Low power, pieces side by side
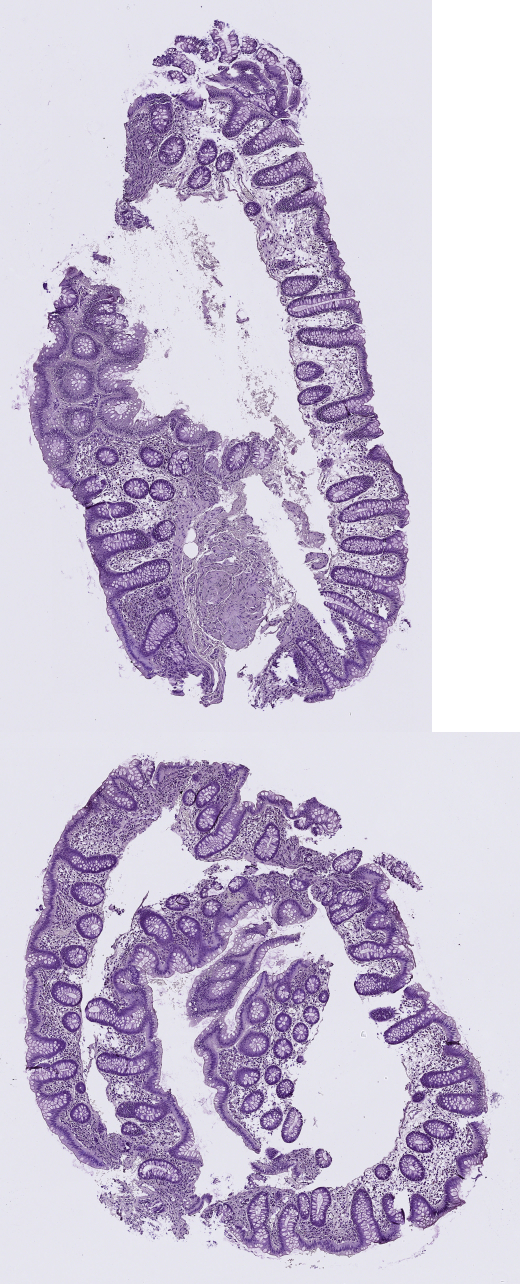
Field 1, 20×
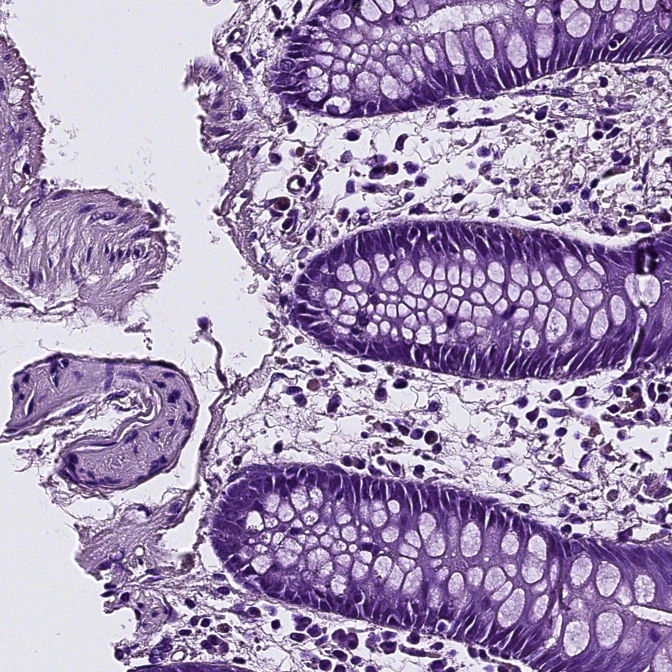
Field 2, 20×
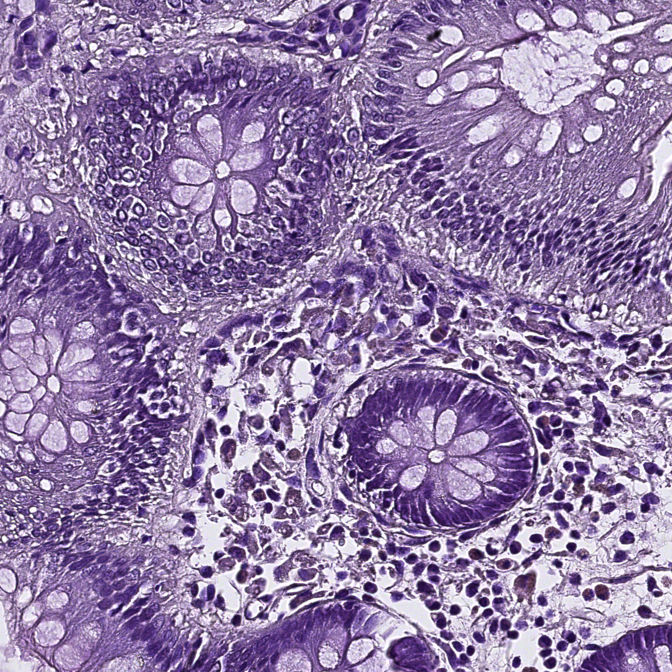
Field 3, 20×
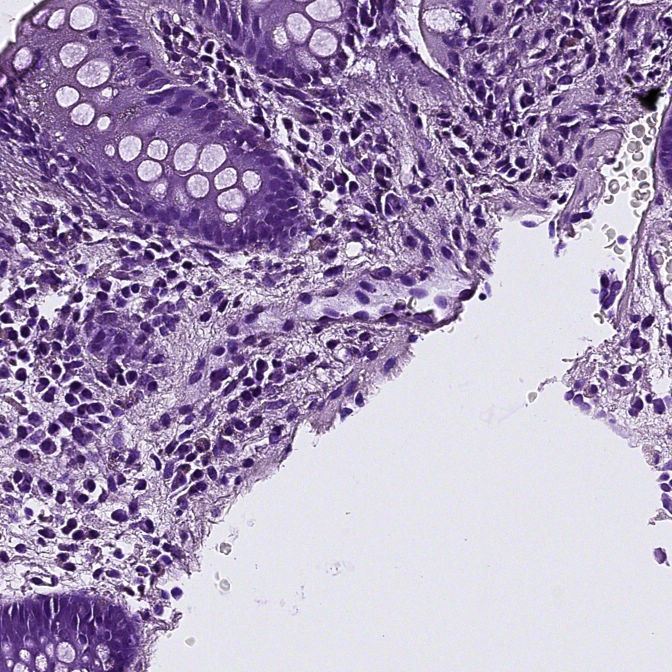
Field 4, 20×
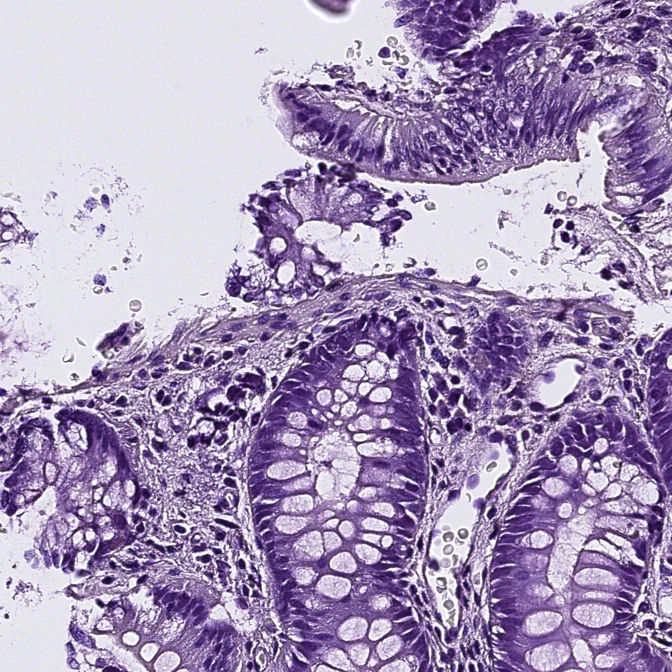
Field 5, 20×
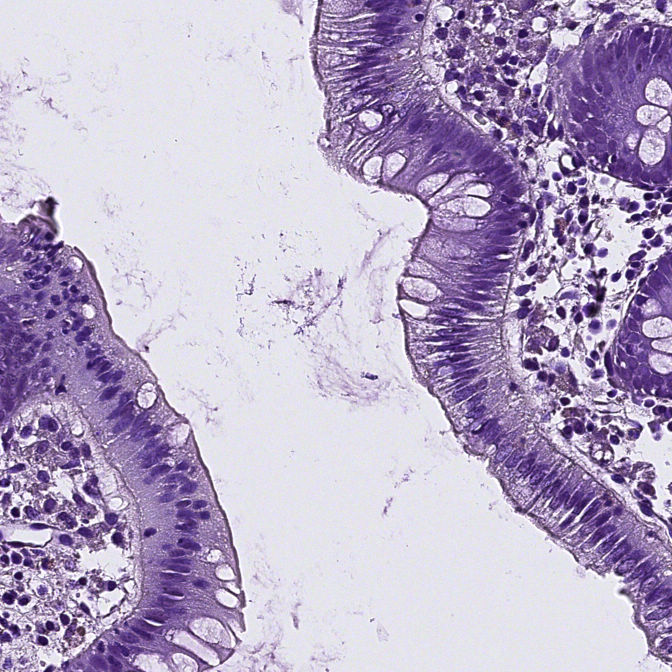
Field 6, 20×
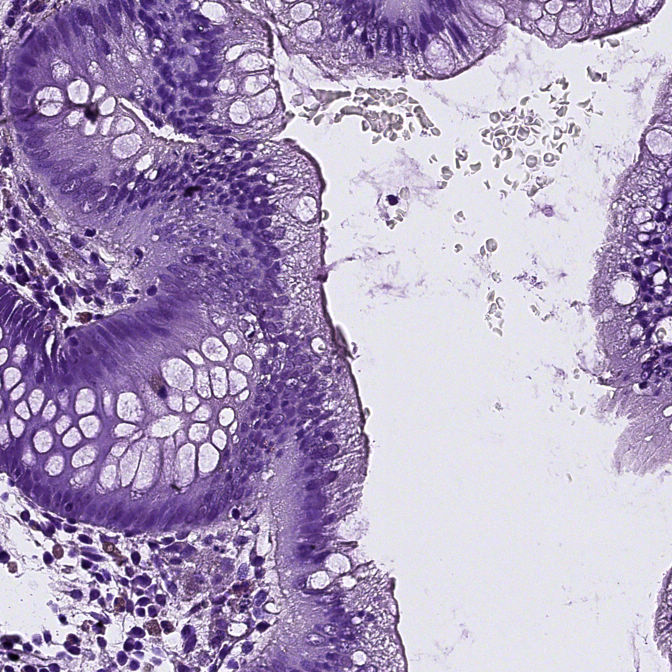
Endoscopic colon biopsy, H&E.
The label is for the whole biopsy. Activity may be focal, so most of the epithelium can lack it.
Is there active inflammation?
Inactive: the epithelium is free of neutrophils.